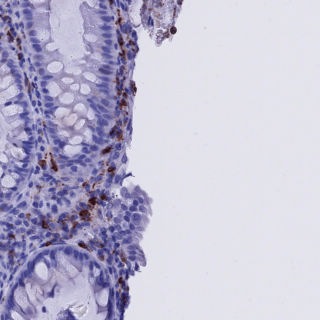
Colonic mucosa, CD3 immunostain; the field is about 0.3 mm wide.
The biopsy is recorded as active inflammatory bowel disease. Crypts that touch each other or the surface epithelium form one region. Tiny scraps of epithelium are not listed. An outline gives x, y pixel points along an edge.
Epithelium:
0,33 0,214 27,182 36,147 23,77
21,0 52,151 65,172 84,173 99,157 115,115 111,0 79,0 77,57 57,41 64,0
116,293 104,267 70,245 34,256 12,283 0,319 41,319 51,302 71,296 75,301 57,319 115,319
131,183 119,189 113,208 122,255 134,270 140,272 142,267 147,266 147,256 141,242 153,215 153,198 138,183
Epithelium makes up about 55% of the tissue, in 4 regions, 3 cut by the border.